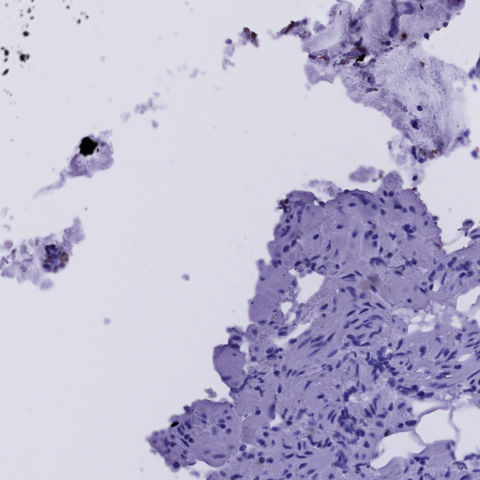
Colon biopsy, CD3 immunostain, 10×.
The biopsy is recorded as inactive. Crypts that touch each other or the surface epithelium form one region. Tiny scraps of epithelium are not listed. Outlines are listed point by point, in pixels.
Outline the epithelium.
There is no epithelium in this field.